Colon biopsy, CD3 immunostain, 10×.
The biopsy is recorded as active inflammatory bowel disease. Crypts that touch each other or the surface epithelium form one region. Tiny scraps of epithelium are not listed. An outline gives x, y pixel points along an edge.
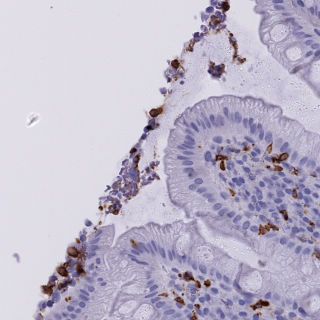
Epithelium:
319,118 308,127 252,94 212,95 173,120 162,157 176,217 120,233 114,223 102,223 83,246 75,288 35,319 188,319 164,283 163,270 173,267 248,303 319,319 319,246 244,214 204,158 216,137 242,136 319,182
246,0 259,17 261,44 319,102 319,0
Epithelium makes up about 55% of the tissue, in 2 regions, 2 cut by the border.